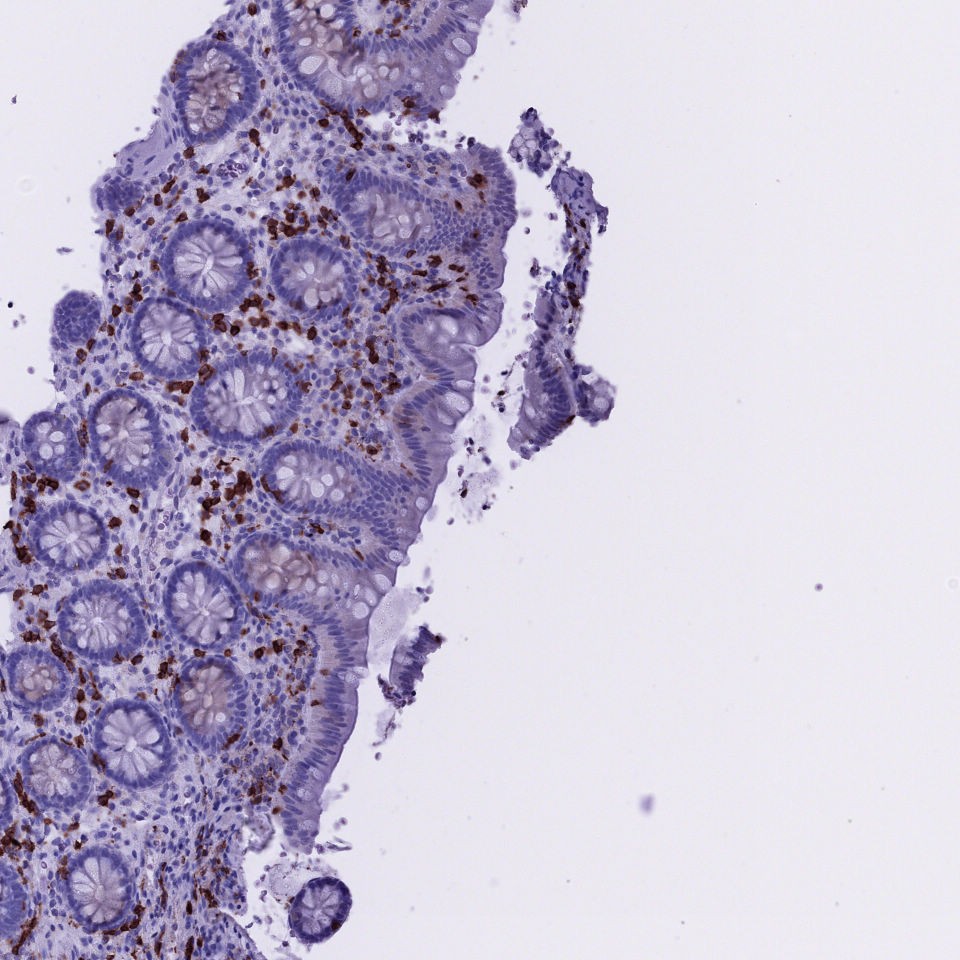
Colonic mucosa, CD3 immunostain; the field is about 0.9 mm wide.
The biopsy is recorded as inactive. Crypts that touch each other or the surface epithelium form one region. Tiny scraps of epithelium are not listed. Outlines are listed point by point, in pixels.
Epithelium:
202,40 177,54 169,77 183,135 195,145 213,145 254,110 261,73 235,45
271,23 285,70 333,112 399,112 423,122 454,95 494,0 440,0 412,34 370,34 355,0 272,0
527,115 514,134 510,150 530,167 544,169 550,164 550,154 556,148 556,142 537,116
136,182 116,177 102,186 97,186 94,189 96,203 112,215 132,210 142,196 141,187
227,223 193,221 171,236 161,267 168,288 181,301 167,296 149,298 133,318 128,333 131,352 156,378 179,381 195,374 207,354 208,338 192,308 229,310 249,286 255,265 251,247 240,231
472,138 458,152 478,182 469,197 341,160 323,171 334,205 369,248 398,261 441,267 457,284 448,301 425,303 400,317 400,341 423,379 392,402 396,461 370,462 307,440 273,447 261,461 263,484 282,510 358,526 362,545 343,550 257,532 233,557 234,580 193,561 172,572 164,592 170,627 195,648 222,649 239,639 244,596 290,614 320,638 308,735 279,786 273,811 285,845 303,853 317,845 322,795 357,723 371,621 408,562 455,454 454,434 474,407 475,351 502,321 504,249 517,218 516,182 501,152
283,244 272,254 271,283 281,301 318,322 347,312 357,299 359,279 342,253 313,238
73,291 55,306 52,329 64,343 82,345 95,334 101,320 102,306 89,294
304,365 286,353 263,348 227,357 198,382 191,396 191,417 214,441 264,442 298,417 310,389
544,292 538,297 536,331 524,368 527,394 521,401 518,420 508,438 510,447 526,459 547,446 560,431 570,425 575,403 581,417 591,424 606,420 614,406 608,381 601,376 594,376 589,368 580,363 571,370 571,378 576,386 573,396 570,393 564,370 553,354 557,341 558,308 553,297
39,412 23,427 23,451 36,472 67,482 77,473 81,462 81,447 74,427 59,413
54,503 37,518 30,530 33,550 45,565 60,573 93,569 108,550 108,533 103,520 96,512 77,502
112,390 93,405 88,415 93,455 103,472 118,484 135,490 153,487 172,465 172,452 155,408 137,392
94,580 61,601 59,633 66,645 82,657 118,664 143,645 146,623 136,601 123,586
424,625 415,636 401,639 392,651 389,683 401,698 412,694 428,655 440,643 440,638
12,648 7,655 5,670 13,695 33,710 49,711 59,706 70,686 63,663 49,651 34,645
37,741 24,751 21,759 23,784 28,793 49,809 70,810 88,798 92,782 84,757 57,738
114,701 94,722 95,762 106,777 122,787 152,788 174,771 175,750 158,713 146,702
194,660 173,682 175,714 193,743 205,752 220,753 229,749 248,726 250,692 241,674 228,661 213,657
0,859 0,941 14,937 23,922 27,895 15,871
0,771 0,831 8,825 11,820 15,798 7,780
95,846 69,862 61,875 61,891 79,923 93,931 102,931 119,923 130,911 134,878 121,854
336,878 326,876 308,881 291,902 288,911 289,926 298,939 306,944 316,944 328,939 342,926 350,912 351,894 345,884
Epithelium makes up about 45% of the tissue, in 23 regions, 3 cut by the border.